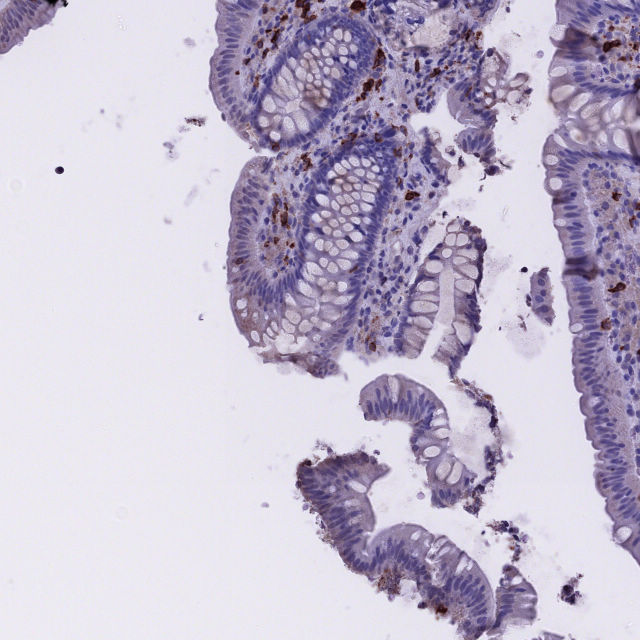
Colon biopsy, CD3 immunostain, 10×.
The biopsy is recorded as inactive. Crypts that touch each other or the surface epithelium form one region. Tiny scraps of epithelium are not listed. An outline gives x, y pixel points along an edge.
Epithelium makes up about 55% of the tissue, in 10 regions, 5 cut by the border.
Epithelium:
58,0 7,0 0,10 0,54 19,44 31,31 50,22 56,13
216,0 217,47 208,84 213,100 239,136 255,138 274,151 299,147 320,135 376,63 379,47 362,21 344,14 326,16 279,54 250,102 243,94 242,61 263,0
394,127 343,145 315,171 285,274 262,263 258,246 274,160 259,155 243,167 229,204 227,286 235,324 268,361 318,378 336,372 395,193 402,141
493,49 470,77 448,91 448,109 463,127 453,144 443,148 443,137 437,132 427,130 423,135 421,160 438,184 449,186 453,182 453,173 464,166 465,156 475,157 493,174 499,172 494,132 499,109 521,105 529,98 528,77 519,73 512,75 509,60
468,29 470,31 480,31 492,15 498,0 461,0 468,14
556,0 548,100 558,126 541,154 544,188 563,256 561,283 572,335 574,383 595,451 595,485 612,521 613,538 639,565 639,479 623,391 608,349 593,228 581,186 582,169 588,162 639,165 639,85 601,84 592,71 590,50 596,24 612,13 639,15 639,0
463,217 449,222 418,269 393,342 396,355 415,358 422,354 437,324 447,326 435,359 451,377 458,374 481,329 479,300 486,243 480,230
369,383 359,396 363,416 369,421 398,421 411,427 410,446 425,468 431,505 451,507 473,497 476,474 456,452 443,401 430,389 399,374 383,375
544,267 531,279 530,299 535,316 542,323 551,325 556,316 550,270
300,466 297,484 352,571 412,582 431,611 455,621 461,639 501,639 509,627 534,621 537,593 514,566 495,592 475,559 444,534 411,523 376,529 370,492 382,467 359,451